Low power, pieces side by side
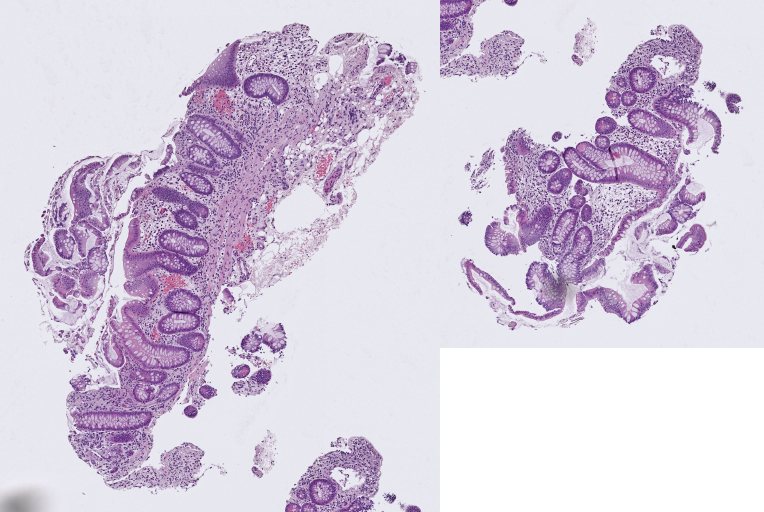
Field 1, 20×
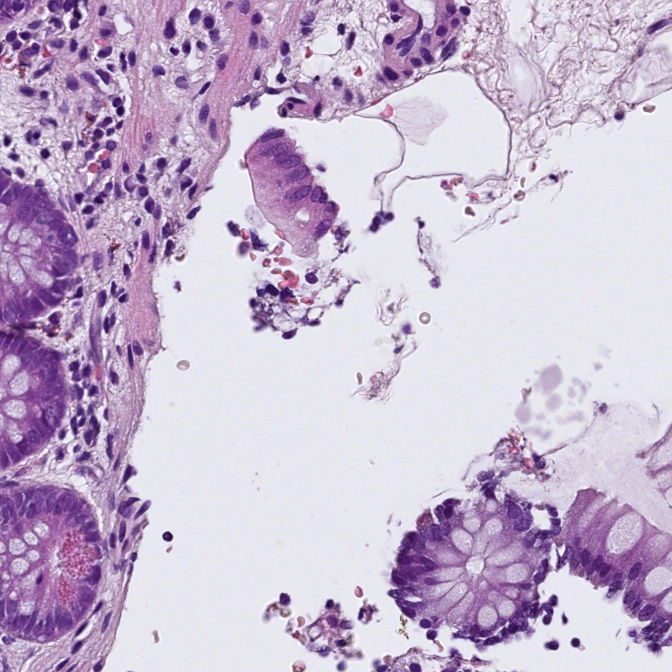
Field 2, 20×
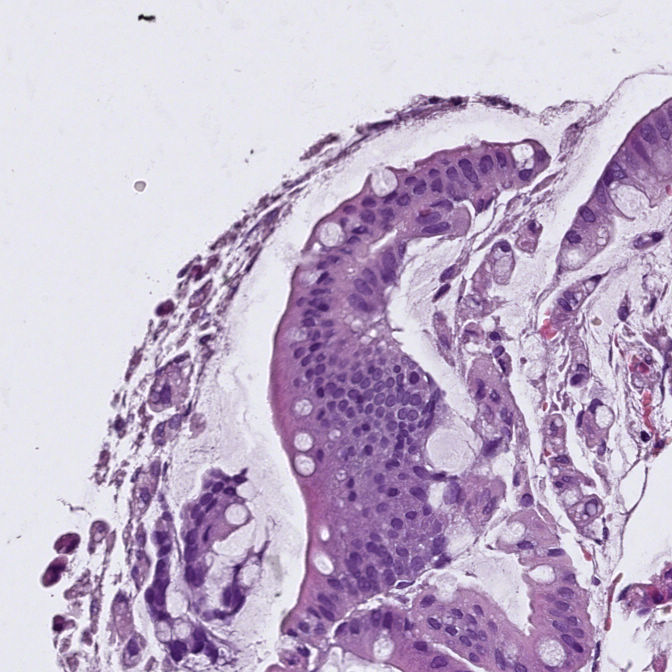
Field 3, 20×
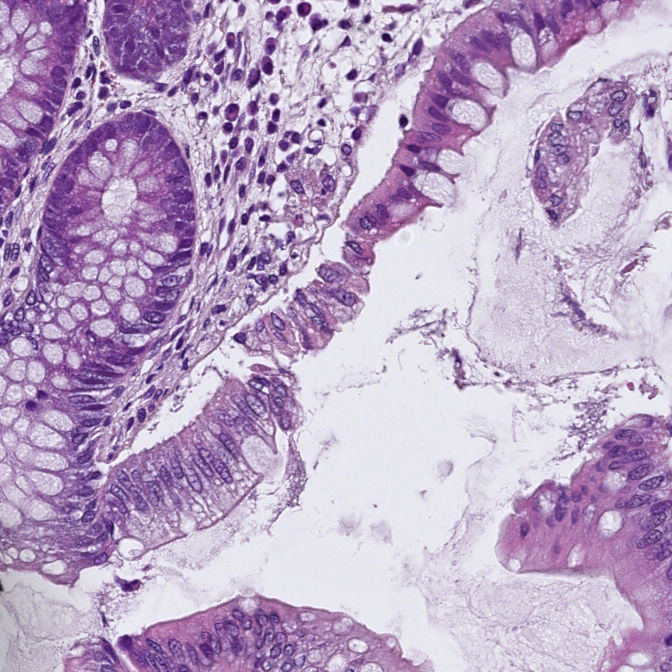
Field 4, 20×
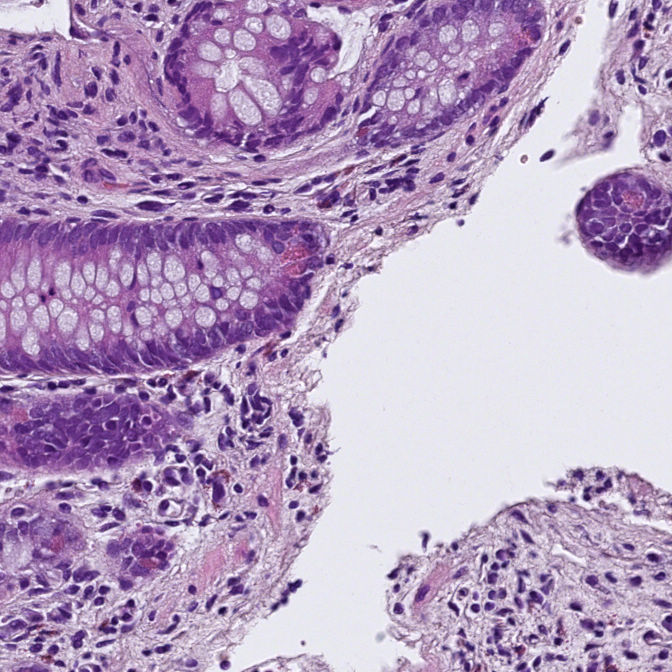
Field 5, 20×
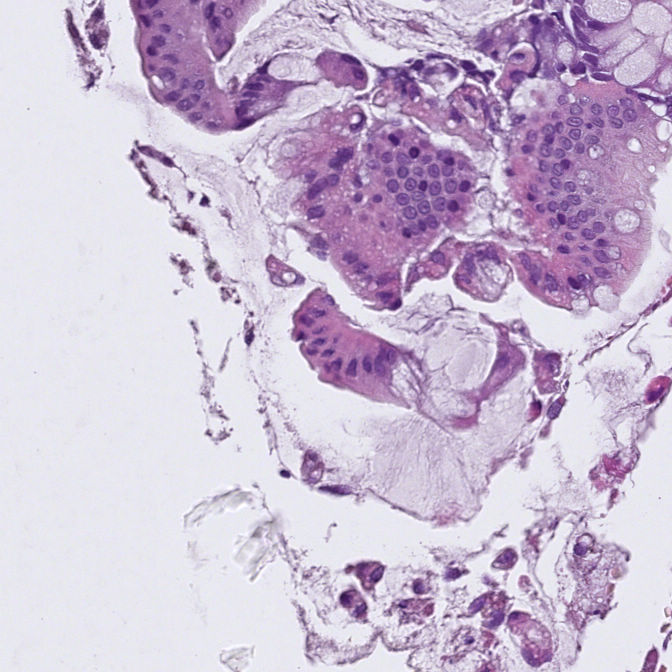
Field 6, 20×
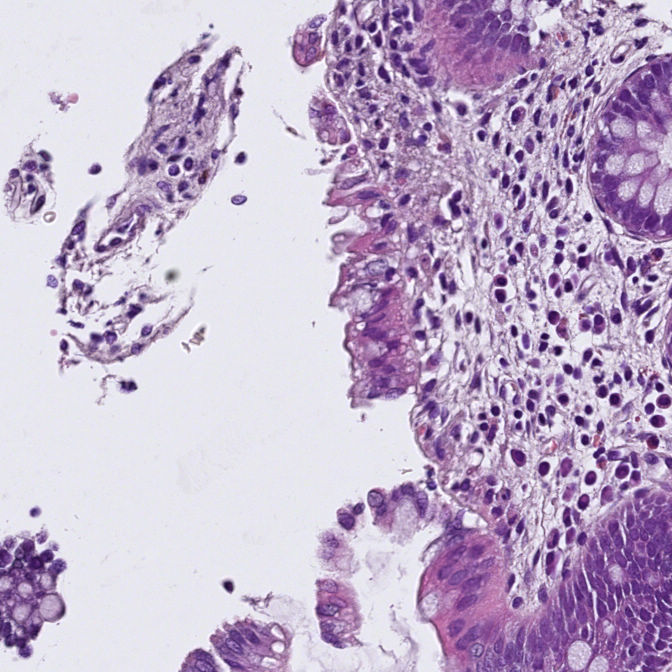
Endoscopic colon biopsy, H&E.
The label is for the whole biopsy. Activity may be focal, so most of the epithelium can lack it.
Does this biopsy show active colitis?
Colonic mucosa without active inflammation.